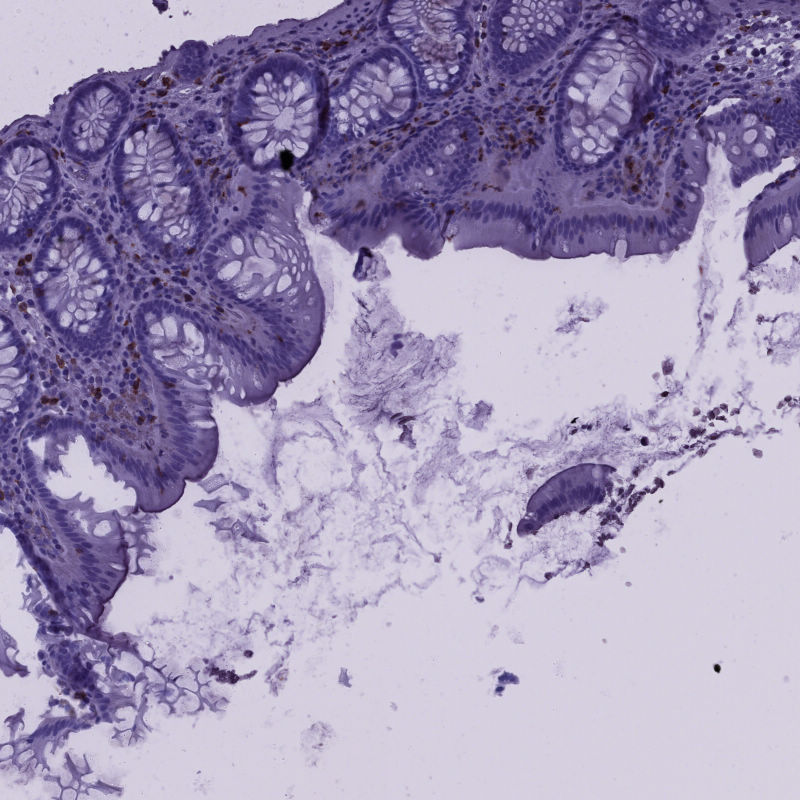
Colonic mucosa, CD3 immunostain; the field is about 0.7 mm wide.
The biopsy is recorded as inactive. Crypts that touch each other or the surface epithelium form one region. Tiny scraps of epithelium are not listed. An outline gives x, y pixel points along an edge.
Epithelium makes up about 55% of the tissue, in 9 regions, 6 cut by the border.
Epithelium:
799,74 774,97 686,126 658,209 583,201 580,183 606,169 639,130 668,64 704,48 720,17 707,0 653,0 640,15 612,18 587,37 557,90 551,146 513,189 489,186 480,128 459,115 403,150 372,185 326,191 310,173 313,162 410,120 423,99 453,95 470,70 471,0 383,0 380,26 391,45 356,60 338,82 288,55 243,78 226,120 243,167 239,212 212,240 210,209 173,126 150,115 123,132 128,93 105,79 80,85 63,117 67,152 98,162 118,139 112,179 141,245 174,263 201,253 212,289 244,321 215,322 163,299 138,308 136,341 159,416 155,451 127,447 73,416 46,415 25,428 23,470 65,561 40,557 2,512 0,533 19,539 35,571 23,575 21,593 45,644 37,653 42,671 86,692 93,706 79,713 66,704 62,715 1,743 0,768 32,780 71,734 101,723 137,739 155,705 179,716 178,704 194,697 188,715 223,711 223,695 205,680 223,681 221,654 202,660 191,686 188,670 146,655 135,637 105,622 124,582 146,574 158,516 213,467 215,402 260,405 317,352 326,299 309,232 350,253 395,236 425,260 448,243 531,260 667,256 692,237 718,154 739,187 799,150; excluding 49,482 53,476 65,473 63,458 71,446 81,440 93,464 131,490 134,502 118,509 99,511 93,499 83,498 79,494 69,497 59,495 50,487
204,41 189,40 173,55 168,72 178,83 193,85 209,74 214,64 213,50
493,73 519,78 543,64 574,31 583,0 496,0 487,28
31,136 18,137 0,149 2,251 17,250 31,239 59,192 61,176 48,144
67,216 45,235 29,278 38,310 74,351 94,357 112,340 119,282 93,227
799,180 769,188 750,204 743,247 751,262 763,262 799,239
0,311 0,443 9,439 16,427 24,422 38,393 38,385 27,344 12,319
609,465 580,463 549,478 530,496 517,532 535,535 553,521 603,502 609,493
0,618 0,670 6,675 24,675 28,670 17,658 17,642 2,626